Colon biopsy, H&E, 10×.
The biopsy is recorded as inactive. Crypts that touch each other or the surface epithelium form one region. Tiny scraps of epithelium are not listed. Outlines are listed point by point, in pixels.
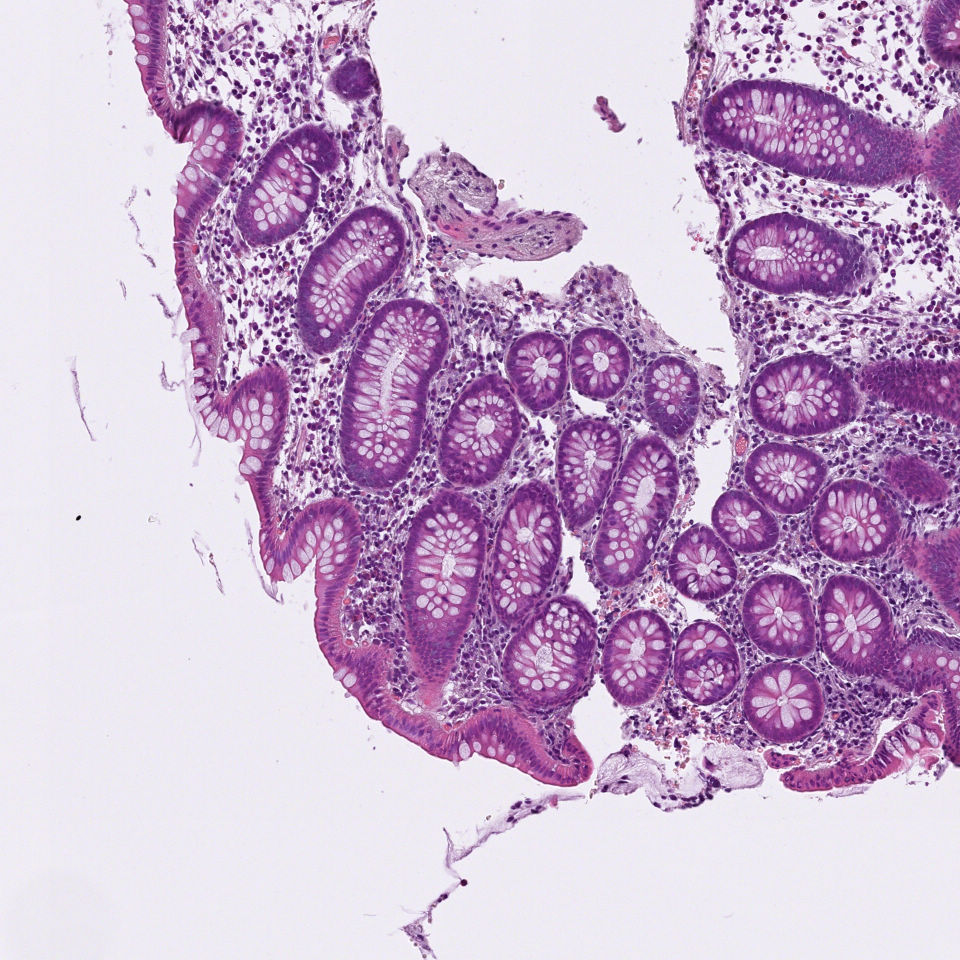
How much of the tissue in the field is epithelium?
About 50%.
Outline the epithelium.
123,0 134,31 135,63 148,101 174,139 192,144 177,183 173,211 174,272 187,330 192,335 191,398 204,425 216,436 243,441 239,472 254,498 260,524 259,554 267,574 276,582 297,578 314,562 318,646 335,678 366,714 385,728 454,763 476,753 546,785 568,788 585,782 594,765 573,731 561,747 570,760 565,766 548,756 519,712 494,708 450,732 439,724 436,703 473,619 487,554 486,526 480,510 469,499 451,491 438,494 412,521 404,548 401,604 412,660 422,681 421,711 406,710 392,696 384,651 344,642 341,611 363,539 357,514 346,503 327,499 309,505 284,531 274,497 274,473 285,440 291,398 288,380 281,370 265,368 245,378 229,394 219,391 216,371 223,318 220,307 199,282 192,260 197,226 222,192 244,140 242,122 213,102 183,104 172,97 166,78 169,0
326,131 305,126 278,141 263,159 234,216 249,243 267,247 305,225 317,203 322,178 336,168 340,158 335,141
362,59 347,62 330,77 330,87 340,98 358,101 372,92 376,77 370,65
706,107 705,130 720,146 844,187 921,178 958,214 959,103 929,133 892,128 835,95 776,79 739,80
936,0 926,11 923,39 939,64 959,72 959,0
388,210 368,206 354,211 308,260 299,281 296,317 299,335 312,352 335,351 369,296 399,267 406,234
727,251 733,275 784,296 836,297 862,284 870,271 870,261 858,242 788,212 749,221 731,238
416,298 375,314 347,368 340,453 347,476 374,491 402,480 417,456 428,389 450,345 439,310
494,375 465,390 444,424 438,461 444,475 457,484 476,488 494,481 520,437 519,409 504,382
630,352 615,333 604,328 581,331 569,350 550,332 535,331 513,344 506,371 521,402 538,412 563,398 570,375 578,391 602,400 615,395 631,373
663,356 652,362 645,371 645,408 660,431 669,439 678,441 691,430 700,412 700,379 698,373 682,358
751,389 749,405 758,423 787,436 829,433 858,412 850,377 819,353 796,353 769,364
862,371 861,388 872,399 959,425 959,360 894,358
657,436 638,440 620,464 623,439 617,428 601,420 572,423 556,452 561,500 534,481 516,493 503,514 488,576 497,615 515,627 501,669 516,699 534,710 576,698 596,645 597,624 581,602 559,595 538,605 562,556 561,517 580,528 604,505 594,564 611,587 637,581 681,482 675,455
668,557 670,579 682,595 700,603 722,597 738,578 732,552 758,553 778,540 778,522 763,504 795,514 818,497 811,530 825,554 843,563 900,555 959,626 959,527 918,535 902,525 880,490 859,480 838,481 823,491 828,473 823,459 799,445 771,442 758,448 745,468 755,496 723,494 712,509 713,527 694,525
887,466 894,485 916,502 934,502 946,495 948,489 946,482 928,465 913,456 900,457
605,639 602,679 627,707 649,701 670,669 683,696 702,707 727,697 740,678 733,642 711,621 698,619 675,638 654,610 640,609 621,618
750,589 743,602 744,625 761,649 796,658 818,642 844,674 876,677 909,698 922,699 870,757 846,755 808,770 799,756 768,750 766,763 785,770 785,787 803,793 873,783 938,750 959,766 959,638 929,628 896,635 887,604 868,583 852,576 828,582 817,614 804,585 790,575 770,574
774,662 751,677 742,699 743,713 763,737 789,743 802,738 820,722 824,699 815,678 805,668